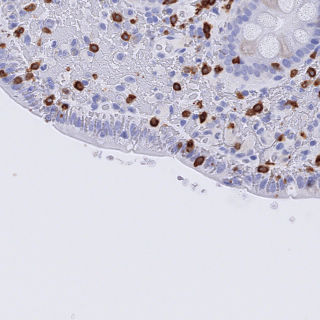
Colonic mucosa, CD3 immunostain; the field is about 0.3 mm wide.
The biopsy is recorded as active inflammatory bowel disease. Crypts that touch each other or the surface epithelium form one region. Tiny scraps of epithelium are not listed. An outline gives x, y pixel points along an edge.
Epithelium makes up about 35% of the tissue, in 2 regions, 2 cut by the border.
Epithelium:
0,28 0,87 48,123 53,122 63,134 99,148 170,156 220,186 243,189 256,196 319,199 317,170 253,168 199,145 168,125 131,115 103,115 73,104 47,89 35,77 18,47 7,40
217,57 230,76 244,82 295,69 319,48 319,0 245,1 226,25; excluding 265,15 272,16 272,37 275,41 272,42 271,57 267,57 262,53 259,41 254,38 249,38 245,33 248,26 252,24 258,26 261,17